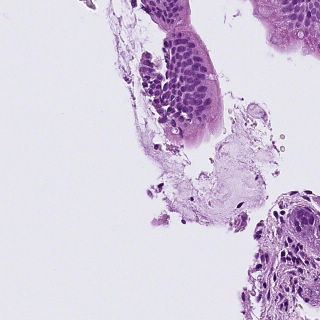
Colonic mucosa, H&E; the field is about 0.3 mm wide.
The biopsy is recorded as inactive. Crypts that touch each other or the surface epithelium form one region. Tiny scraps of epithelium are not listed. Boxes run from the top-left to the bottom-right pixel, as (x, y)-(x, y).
Epithelium:
(139, 0)-(224, 146)
(250, 0)-(319, 59)
(287, 206)-(319, 242)
Epithelium makes up about 35% of the tissue, in 3 regions, 3 cut by the border.